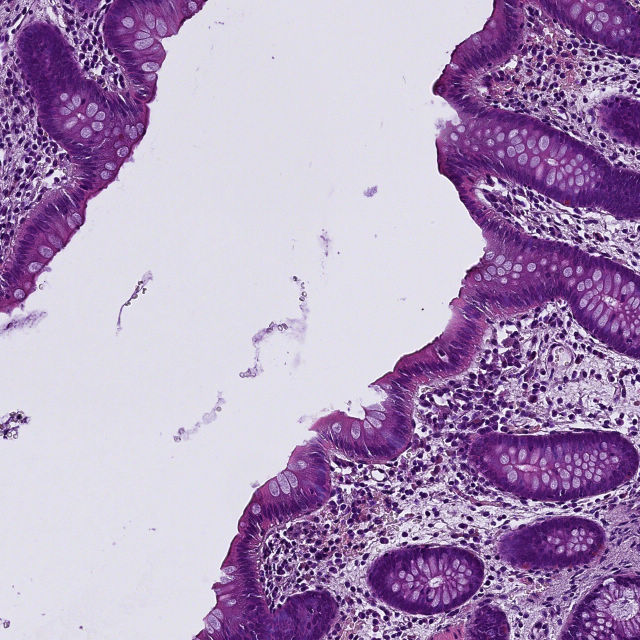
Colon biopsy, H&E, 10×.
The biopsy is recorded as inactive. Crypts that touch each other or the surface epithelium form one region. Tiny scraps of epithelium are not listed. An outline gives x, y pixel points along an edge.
Epithelium:
208,0 115,2 103,31 126,76 117,94 84,75 57,28 38,21 20,34 19,66 41,124 70,156 71,172 30,214 0,268 0,313 19,307 36,290 44,270 85,224 89,202 131,158 150,122 166,56 162,41
624,0 494,0 483,29 454,51 436,83 456,115 436,141 437,165 481,230 484,254 468,272 445,331 376,383 383,400 362,418 337,412 319,420 280,475 255,492 214,586 216,604 194,639 324,638 338,613 329,593 309,591 269,610 259,582 261,544 273,528 328,500 332,452 376,463 402,453 418,391 466,370 500,316 564,301 593,337 639,361 639,275 567,243 528,235 481,197 484,186 509,180 563,205 639,219 639,173 613,166 535,117 490,107 478,92 483,73 522,41 528,6 614,51 639,56 639,14
606,98 599,108 601,121 614,137 639,147 639,100 617,95
639,468 638,452 615,431 490,433 479,437 469,454 471,462 498,489 536,502 563,503 597,496 630,480
367,572 370,587 386,604 430,616 468,601 479,590 485,567 463,548 415,545 390,551
465,635 465,639 509,639 511,629 504,612 495,606 484,604 475,613
606,535 590,519 562,516 510,532 500,541 499,552 509,565 521,569 572,568 593,561 604,548
639,576 621,574 602,579 574,607 558,639 639,639
Epithelium makes up about 50% of the tissue, in 8 regions, 6 cut by the border.